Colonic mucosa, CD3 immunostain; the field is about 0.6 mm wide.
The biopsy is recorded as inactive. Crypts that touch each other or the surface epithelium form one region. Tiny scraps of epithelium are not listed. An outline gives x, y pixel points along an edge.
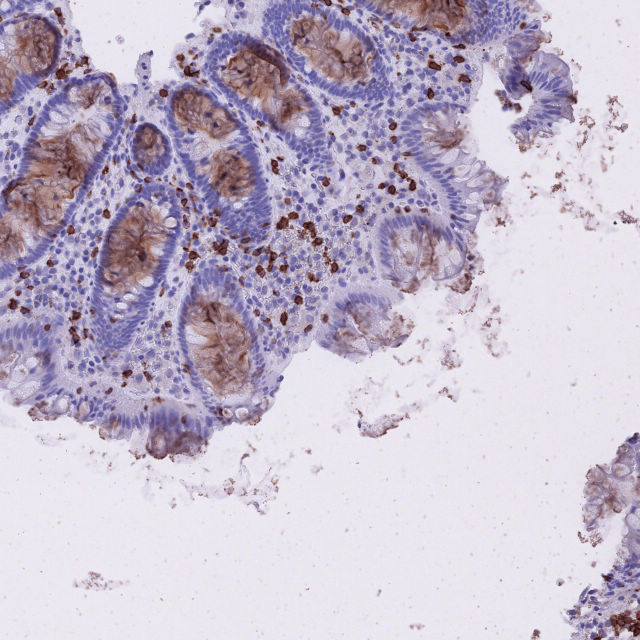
Epithelium:
(106, 73) (66, 83) (31, 126) (17, 175) (1, 194) (0, 282) (36, 263) (63, 233) (123, 128) (126, 103)
(48, 0) (0, 0) (0, 124) (60, 60) (60, 30) (39, 14) (24, 13)
(185, 84) (166, 108) (173, 140) (152, 123) (142, 124) (131, 143) (135, 165) (158, 176) (173, 163) (176, 149) (227, 234) (244, 245) (260, 244) (270, 234) (273, 205) (253, 134) (211, 92)
(224, 35) (207, 57) (210, 79) (235, 105) (274, 131) (316, 180) (331, 189) (338, 163) (318, 103) (263, 41) (242, 32)
(268, 3) (260, 19) (262, 35) (282, 47) (316, 87) (340, 99) (384, 100) (390, 90) (389, 70) (356, 24) (307, 0)
(463, 103) (425, 104) (400, 125) (403, 152) (439, 192) (443, 215) (397, 213) (380, 222) (374, 246) (381, 285) (345, 288) (333, 296) (315, 337) (322, 349) (352, 362) (382, 350) (395, 331) (393, 307) (404, 293) (414, 292) (427, 278) (451, 282) (471, 269) (477, 226) (500, 197) (501, 184) (468, 148) (468, 107)
(350, 0) (401, 29) (436, 34) (459, 48) (504, 46) (503, 86) (516, 99) (532, 99) (510, 128) (520, 146) (553, 139) (558, 125) (572, 119) (577, 97) (570, 69) (544, 48) (536, 0)
(164, 182) (140, 184) (106, 232) (90, 307) (95, 346) (114, 357) (134, 340) (175, 255) (182, 211) (175, 191)
(284, 377) (273, 370) (237, 278) (225, 266) (199, 272) (179, 310) (177, 339) (193, 403) (132, 398) (104, 383) (76, 386) (61, 367) (66, 326) (60, 317) (0, 319) (0, 390) (34, 418) (90, 423) (108, 440) (137, 436) (157, 460) (193, 454) (215, 431) (258, 420)
(638, 431) (625, 438) (609, 462) (594, 465) (584, 491) (584, 525) (596, 542) (604, 540) (611, 528) (609, 522) (623, 510) (626, 511) (618, 566) (623, 572) (639, 570)
Epithelium makes up about 55% of the tissue, in 10 regions, 6 cut by the border.